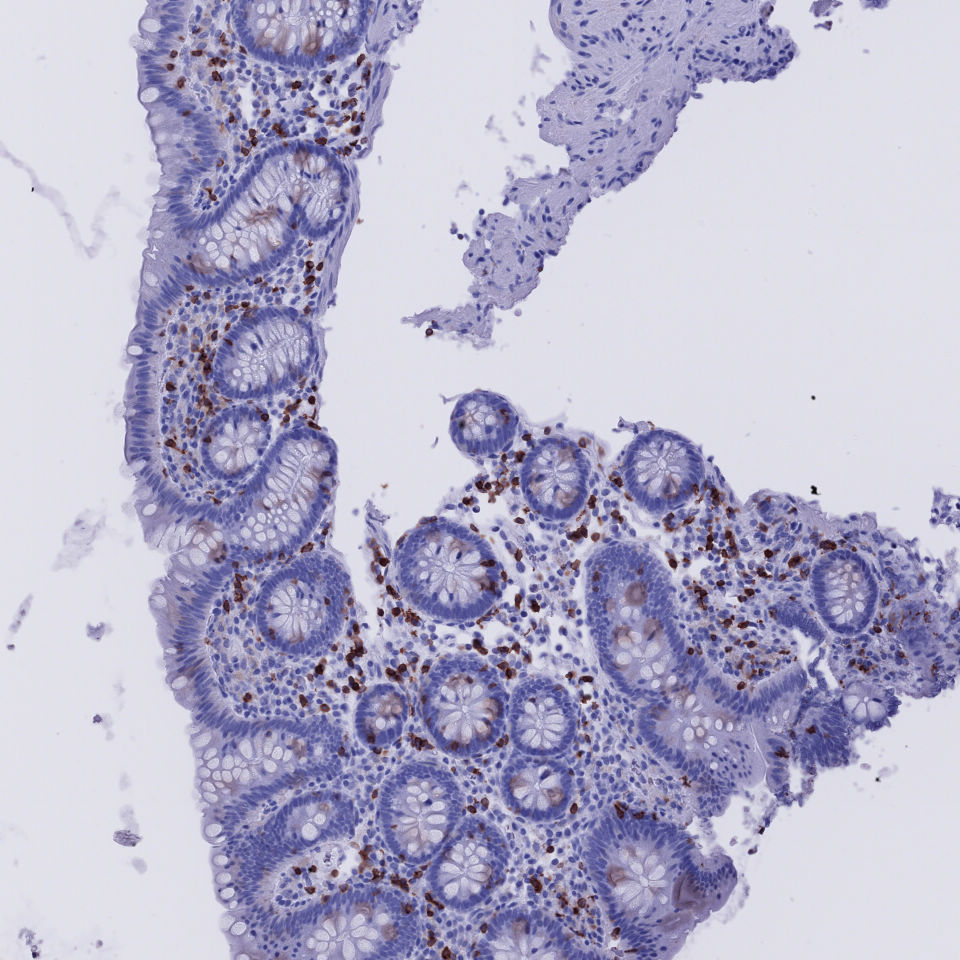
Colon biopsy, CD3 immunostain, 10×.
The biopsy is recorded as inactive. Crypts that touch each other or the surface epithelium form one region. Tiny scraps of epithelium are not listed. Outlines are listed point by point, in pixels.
Epithelium:
145,0 133,43 137,99 146,112 160,177 147,225 135,322 124,349 129,371 122,403 123,455 134,480 132,496 143,537 168,554 166,571 153,584 148,606 156,622 165,682 190,714 201,834 210,847 213,891 224,909 222,930 229,957 401,959 414,946 420,922 416,901 402,890 342,884 299,909 282,909 273,901 275,879 283,868 317,845 346,838 355,827 355,810 346,795 320,790 298,795 263,823 259,813 287,790 337,775 347,757 347,731 325,716 241,718 221,697 203,636 210,607 228,577 240,568 294,552 311,535 331,499 337,447 313,427 287,431 269,447 266,410 237,404 214,417 200,445 203,464 213,477 231,482 255,473 231,500 214,504 185,498 159,459 161,343 179,303 194,289 233,286 274,270 300,236 320,240 340,229 350,180 343,163 327,149 286,141 260,154 218,208 199,212 193,205 197,185 219,161 224,143 214,120 198,107 178,76 178,50 193,0
232,23 256,59 309,70 360,48 374,0 238,0
313,323 290,307 244,315 216,351 213,384 225,397 239,400 285,391 308,373 322,349
496,393 477,390 464,395 455,405 450,418 450,435 456,446 468,455 496,452 514,437 518,421 515,410
551,436 540,440 527,454 520,471 521,486 536,513 566,520 585,502 589,464 573,441
659,428 637,437 622,464 628,492 652,514 687,502 704,475 704,462 696,447 682,435
331,554 304,557 271,575 261,587 253,611 255,625 264,639 284,654 311,655 331,644 343,628 351,599 351,575
426,518 405,536 396,556 397,578 407,600 443,621 483,616 499,591 501,566 491,547 461,524
587,561 586,624 600,667 639,704 637,733 706,826 760,784 788,805 794,766 811,774 848,765 856,733 899,711 889,688 854,677 831,689 801,665 757,687 734,683 683,637 672,576 655,553 622,542
767,610 770,617 780,625 798,630 815,646 821,644 823,640 821,630 807,609 798,601 782,597
836,550 814,566 811,589 816,611 825,624 836,633 854,635 861,632 874,615 878,586 864,558 848,550
900,602 888,615 890,627 911,657 919,661 932,660 937,655 938,643 930,626 930,611 920,600
389,684 373,687 356,707 355,733 366,745 387,745 401,734 409,713 408,699
405,764 379,794 377,816 386,844 404,862 429,862 434,896 466,912 502,882 509,859 505,839 480,817 463,818 463,794 445,769 430,761
456,655 443,658 423,683 421,716 439,748 467,757 501,734 505,690 483,661
536,674 519,684 512,696 510,737 526,757 506,766 501,792 514,813 548,821 558,817 572,797 568,768 549,758 569,748 577,734 577,718 566,689
735,862 718,848 704,853 690,833 653,814 610,807 586,836 584,860 621,953 587,948 547,913 522,906 484,924 472,959 673,959 735,891
Epithelium makes up about 50% of the tissue, in 17 regions, 3 cut by the border.